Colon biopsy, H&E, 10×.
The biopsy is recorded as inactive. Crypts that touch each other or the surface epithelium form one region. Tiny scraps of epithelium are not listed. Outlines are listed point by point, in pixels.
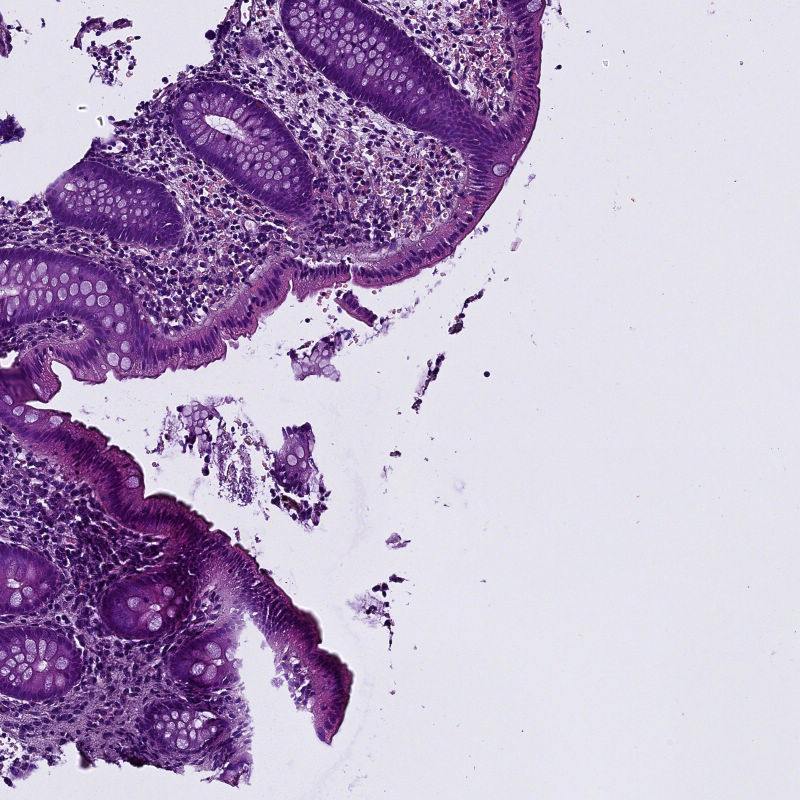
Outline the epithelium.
546,0 500,0 512,34 516,70 512,102 502,119 484,116 413,38 357,0 282,1 280,20 295,49 333,84 387,120 429,134 463,157 463,188 449,217 395,253 361,264 319,266 282,257 200,328 170,338 142,315 137,300 110,271 88,258 33,247 0,249 0,332 52,318 75,319 85,327 83,338 42,345 0,370 0,421 32,449 86,479 120,523 161,535 171,545 168,563 124,580 104,597 100,614 106,626 126,639 155,639 188,616 205,588 218,583 226,592 232,612 186,642 169,661 173,677 204,694 238,680 235,653 247,617 302,685 322,741 332,738 343,723 351,672 320,646 323,640 314,618 292,602 254,557 164,493 146,495 139,464 100,432 65,412 32,405 47,404 61,388 52,364 89,384 104,381 109,372 120,379 142,379 167,370 194,370 254,332 289,294 305,298 326,289 337,289 335,300 341,308 372,327 376,315 351,291 340,288 351,283 378,290 415,277 450,256 495,202 531,140 541,107
182,92 171,117 197,157 276,212 296,221 313,213 308,159 265,104 214,81 195,82
47,189 46,204 56,220 124,244 167,249 185,231 183,217 162,185 93,160 74,165
355,332 349,328 340,328 326,334 315,344 309,353 299,353 292,348 287,355 290,359 291,367 295,372 296,379 298,381 304,381 311,376 316,376 318,378 324,377 339,381 341,376 332,365 331,360 343,348 345,341 354,342 358,339
193,398 176,407 187,420 186,433 179,443 183,454 194,454 196,448 200,456 209,457 225,443 228,436 226,425 214,404 204,405
309,423 284,428 283,448 272,454 271,476 274,483 300,497 310,493 311,475 316,468 313,460 316,438
0,629 0,693 30,702 63,697 79,681 84,671 81,652 62,633 38,626
0,541 0,615 24,616 37,611 56,596 57,570 37,552
212,703 199,697 159,700 145,710 139,727 166,756 199,759 215,752 231,729
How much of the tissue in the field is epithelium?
About 45%.